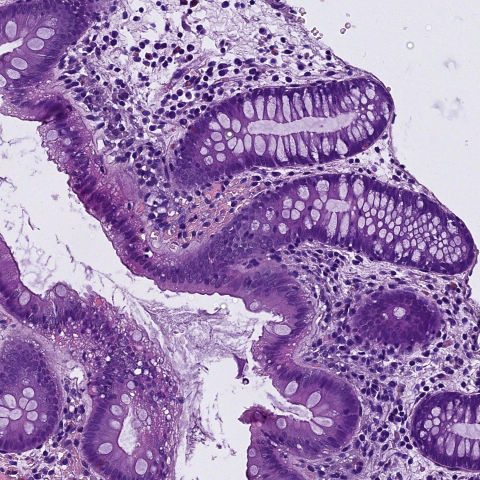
Colonic mucosa, H&E; the field is about 0.4 mm wide.
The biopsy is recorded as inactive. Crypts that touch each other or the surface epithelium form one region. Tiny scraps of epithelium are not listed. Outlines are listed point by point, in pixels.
Epithelium:
(0, 6) (0, 47) (16, 44) (0, 56) (4, 105) (14, 117) (38, 123) (70, 187) (101, 224) (122, 263) (161, 290) (228, 296) (252, 313) (273, 317) (252, 356) (277, 391) (310, 416) (298, 419) (261, 406) (252, 409) (246, 418) (246, 476) (305, 479) (282, 453) (306, 459) (335, 453) (355, 433) (361, 407) (346, 382) (296, 360) (296, 349) (314, 322) (312, 303) (300, 284) (278, 266) (251, 270) (250, 259) (284, 245) (321, 242) (381, 263) (451, 276) (476, 260) (471, 233) (458, 217) (423, 194) (366, 175) (326, 173) (261, 194) (193, 249) (161, 248) (149, 232) (156, 218) (147, 199) (104, 165) (76, 111) (42, 92) (58, 60) (85, 34) (101, 7) (95, 0) (29, 0)
(392, 96) (370, 76) (237, 94) (211, 107) (189, 129) (170, 171) (175, 183) (189, 190) (255, 168) (310, 167) (347, 158) (380, 138) (395, 108)
(0, 234) (1, 305) (37, 333) (76, 337) (92, 353) (92, 407) (81, 442) (86, 460) (105, 479) (172, 479) (175, 450) (160, 419) (172, 390) (147, 332) (117, 322) (106, 302) (82, 297) (65, 283) (44, 294) (33, 291)
(26, 336) (12, 337) (0, 353) (0, 451) (10, 454) (45, 443) (64, 401) (49, 356)
(440, 313) (427, 299) (408, 290) (379, 291) (354, 317) (355, 339) (411, 351) (434, 339) (440, 329)
(427, 396) (411, 420) (411, 436) (418, 449) (440, 466) (479, 471) (479, 394) (443, 391)
Epithelium makes up about 50% of the tissue, in 6 regions, 4 cut by the border.